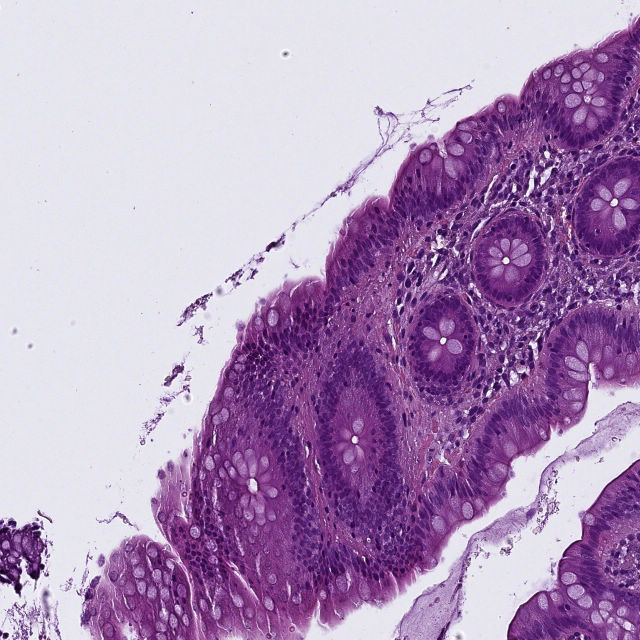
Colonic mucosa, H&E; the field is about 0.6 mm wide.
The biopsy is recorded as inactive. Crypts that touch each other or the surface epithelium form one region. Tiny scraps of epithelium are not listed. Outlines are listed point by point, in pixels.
Epithelium makes up about 65% of the tissue, in 6 regions, 4 cut by the border.
Epithelium:
639,17 419,147 389,193 348,220 324,275 252,316 200,444 159,474 153,505 171,548 129,539 83,593 81,622 98,639 302,639 313,619 334,626 387,603 501,498 516,459 581,421 591,388 639,381 639,306 578,308 459,460 415,486 394,378 359,318 400,246 499,174 510,143 582,150 610,135 639,75
521,213 488,225 474,245 476,284 487,298 507,306 527,299 539,287 549,263 539,227
639,159 626,157 607,164 587,181 577,198 576,234 595,255 615,257 639,238
438,294 423,306 411,325 407,357 418,389 425,395 447,399 455,396 474,360 478,331 460,297
639,460 583,514 580,537 563,554 554,586 519,608 507,639 560,639 572,633 639,639 639,592 618,586 605,573 606,550 639,524
36,524 25,524 17,529 0,528 2,582 17,584 25,571 33,578 39,575 41,555 45,546 41,539 40,528